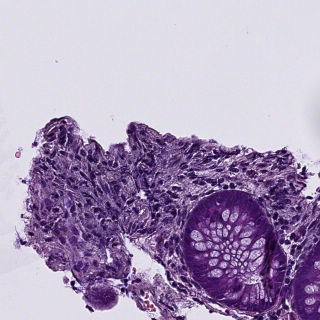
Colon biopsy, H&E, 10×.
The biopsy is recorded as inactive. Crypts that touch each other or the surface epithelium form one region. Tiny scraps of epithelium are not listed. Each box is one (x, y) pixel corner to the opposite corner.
Epithelium:
(182, 191) to (288, 314)
(292, 241) to (319, 319)
(83, 285) to (118, 311)
Epithelium makes up about 25% of the tissue, in 3 regions, 1 cut by the border.